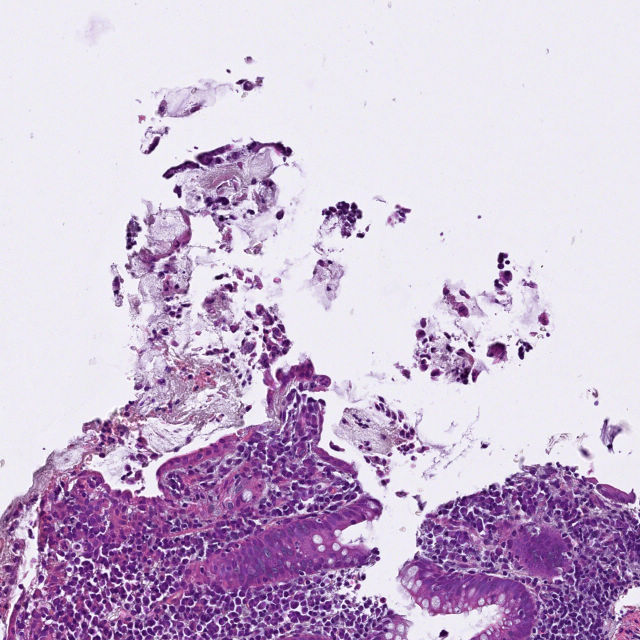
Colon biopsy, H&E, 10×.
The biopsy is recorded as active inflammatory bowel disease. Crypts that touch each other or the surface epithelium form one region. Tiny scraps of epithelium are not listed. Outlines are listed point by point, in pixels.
Epithelium:
331,380 326,375 317,374 312,361 308,358 300,365 293,366 287,372 279,369 274,377 269,375 264,380 265,385 269,388 267,394 268,406 270,408 275,407 276,395 291,382 311,382 316,385 315,390 321,392 331,385
234,439 231,435 225,436 206,447 185,455 174,457 165,462 157,470 157,475 161,476 179,468 193,466 202,461 226,455 231,451
382,504 366,495 335,513 272,527 219,558 211,570 227,584 246,587 373,564 379,559 377,548 369,548 361,537 342,543 340,536 351,525 377,519
320,411 318,413 318,427 316,434 310,443 311,449 317,457 323,462 330,465 335,469 347,473 354,479 357,479 358,472 351,465 341,459 332,456 318,446 318,443 321,437 324,420 323,413
596,486 596,490 601,496 621,505 631,504 636,499 636,494 633,491 627,493 606,483 599,483
409,623 405,617 390,612 370,639 408,639
399,571 398,580 417,605 434,616 465,614 495,605 497,619 470,639 526,639 536,621 532,595 517,581 483,574 447,574 420,557 408,561
523,533 514,543 515,555 530,573 546,578 557,575 567,561 567,547 559,535 549,528
Epithelium makes up about 10% of the tissue, in 8 regions, 2 cut by the border.